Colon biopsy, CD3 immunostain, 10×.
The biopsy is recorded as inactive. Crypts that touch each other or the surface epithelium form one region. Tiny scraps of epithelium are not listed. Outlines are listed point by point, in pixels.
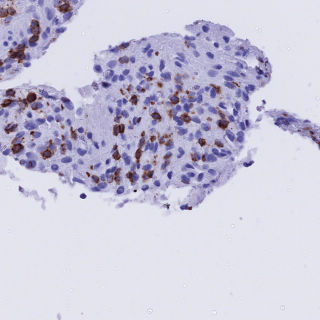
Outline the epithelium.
There is no epithelium in this field.